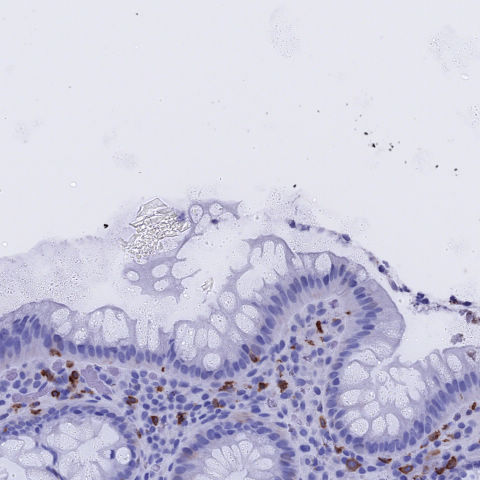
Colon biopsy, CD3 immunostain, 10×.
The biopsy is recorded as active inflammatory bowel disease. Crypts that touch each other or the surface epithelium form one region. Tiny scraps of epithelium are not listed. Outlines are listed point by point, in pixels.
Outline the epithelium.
(479, 404) (479, 345) (402, 361) (405, 317) (368, 268) (331, 250) (297, 250) (274, 233) (247, 241) (245, 264) (229, 271) (204, 313) (181, 317) (169, 328) (158, 319) (154, 337) (143, 335) (139, 320) (112, 303) (81, 314) (57, 298) (44, 298) (0, 317) (0, 374) (40, 358) (68, 358) (221, 383) (270, 355) (296, 313) (333, 298) (347, 320) (327, 375) (324, 407) (343, 444) (368, 457) (396, 457) (417, 448) (462, 407)
(137, 430) (126, 415) (89, 402) (23, 413) (0, 425) (0, 479) (133, 479) (141, 465)
(297, 454) (271, 424) (233, 417) (193, 436) (171, 479) (297, 479)
(479, 458) (472, 459) (464, 463) (450, 479) (479, 479)
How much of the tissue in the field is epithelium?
About 55%.